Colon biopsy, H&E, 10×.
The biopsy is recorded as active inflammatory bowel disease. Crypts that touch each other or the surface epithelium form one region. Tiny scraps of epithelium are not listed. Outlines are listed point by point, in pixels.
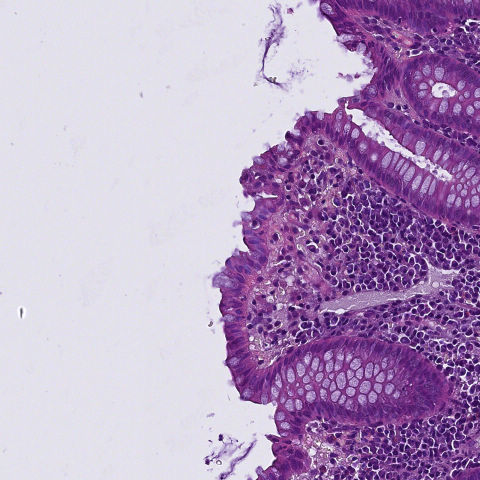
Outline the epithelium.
(479, 0) (319, 0) (321, 15) (350, 41) (352, 52) (367, 60) (372, 77) (334, 110) (303, 116) (281, 144) (257, 157) (241, 176) (244, 191) (253, 200) (252, 209) (241, 218) (246, 249) (235, 251) (214, 284) (220, 294) (231, 378) (243, 400) (275, 408) (273, 460) (249, 479) (291, 479) (305, 472) (311, 460) (303, 442) (306, 426) (314, 420) (362, 424) (419, 418) (440, 411) (450, 398) (445, 378) (415, 351) (363, 336) (314, 341) (270, 364) (252, 347) (249, 303) (254, 280) (269, 261) (272, 226) (286, 199) (280, 179) (297, 165) (310, 138) (333, 143) (418, 210) (479, 228) (479, 154) (416, 125) (391, 107) (393, 98) (403, 96) (427, 119) (479, 136) (479, 74) (446, 54) (399, 57) (364, 33) (353, 16) (377, 15) (426, 34) (454, 20) (479, 20)
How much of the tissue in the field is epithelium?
About 45%.